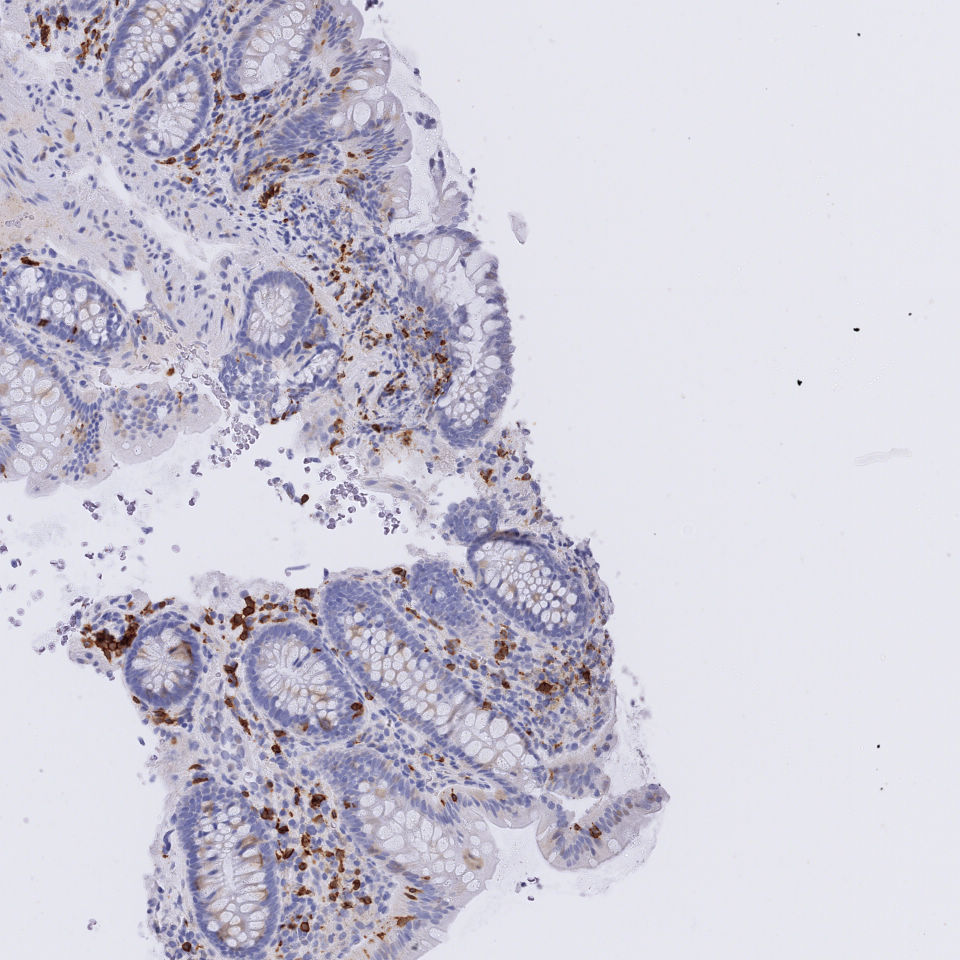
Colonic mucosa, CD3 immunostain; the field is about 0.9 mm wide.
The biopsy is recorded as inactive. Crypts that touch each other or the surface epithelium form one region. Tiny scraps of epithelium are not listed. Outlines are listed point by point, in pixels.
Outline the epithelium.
(214, 0) (135, 0) (108, 49) (103, 68) (108, 97) (116, 102) (136, 98) (182, 49)
(197, 62) (190, 61) (168, 75) (132, 118) (131, 139) (148, 156) (180, 155) (201, 133) (212, 103) (212, 86)
(268, 0) (234, 37) (224, 87) (235, 101) (269, 98) (320, 59) (330, 79) (326, 91) (286, 119) (266, 149) (280, 158) (314, 142) (336, 142) (353, 154) (340, 182) (359, 215) (391, 233) (401, 299) (445, 330) (450, 369) (434, 407) (440, 434) (458, 450) (473, 448) (507, 404) (516, 347) (499, 260) (464, 227) (471, 197) (449, 178) (439, 146) (427, 162) (434, 189) (428, 217) (410, 207) (413, 135) (389, 87) (392, 50) (380, 38) (361, 36) (364, 17) (352, 0)
(0, 317) (0, 483) (25, 478) (33, 498) (62, 483) (90, 488) (112, 474) (106, 447) (123, 463) (140, 463) (171, 448) (180, 431) (199, 433) (219, 419) (201, 394) (164, 381) (81, 391)
(7, 275) (7, 302) (23, 321) (49, 336) (101, 355) (121, 352) (134, 342) (133, 326) (95, 281) (32, 262)
(290, 270) (270, 270) (252, 282) (237, 344) (219, 361) (225, 392) (261, 426) (317, 404) (342, 378) (344, 344) (313, 309) (308, 284)
(451, 507) (445, 524) (465, 547) (475, 582) (505, 615) (552, 639) (587, 628) (592, 606) (582, 581) (539, 541) (504, 528) (499, 502) (480, 497)
(174, 620) (142, 630) (126, 650) (123, 665) (131, 691) (158, 708) (178, 704) (192, 693) (202, 671) (196, 634)
(261, 630) (244, 656) (254, 702) (301, 734) (331, 741) (355, 734) (364, 709) (320, 638) (297, 623)
(324, 590) (327, 634) (364, 692) (493, 787) (434, 800) (371, 750) (316, 757) (356, 848) (402, 884) (385, 932) (350, 959) (418, 959) (440, 944) (501, 864) (489, 822) (533, 825) (550, 867) (576, 873) (621, 856) (670, 795) (655, 781) (610, 793) (616, 714) (584, 755) (548, 763) (514, 715) (458, 677) (371, 586) (336, 578); excluding (596, 799) (596, 802) (590, 808) (587, 809) (585, 811) (585, 813) (576, 821) (575, 820) (575, 813) (573, 811) (569, 811) (563, 807) (563, 800) (564, 799) (579, 800) (589, 797)
(417, 563) (410, 586) (424, 612) (473, 647) (483, 644) (486, 638) (483, 621) (459, 585) (452, 566) (439, 559)
(210, 777) (180, 799) (173, 816) (194, 919) (224, 959) (258, 959) (280, 921) (278, 853) (248, 797)
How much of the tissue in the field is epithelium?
About 45%.